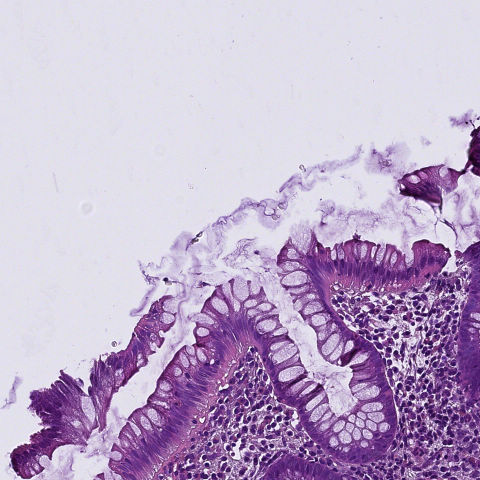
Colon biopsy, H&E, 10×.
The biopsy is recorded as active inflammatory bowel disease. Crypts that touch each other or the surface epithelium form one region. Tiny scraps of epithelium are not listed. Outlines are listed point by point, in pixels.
Epithelium:
(478, 126) (470, 134) (471, 140) (469, 143) (467, 151) (468, 160) (466, 165) (466, 170) (479, 177) (479, 126)
(449, 252) (427, 240) (404, 251) (391, 243) (358, 237) (332, 246) (316, 237) (304, 245) (289, 241) (280, 251) (276, 264) (281, 286) (314, 331) (318, 352) (328, 363) (350, 370) (348, 386) (355, 403) (343, 414) (331, 407) (327, 390) (309, 375) (298, 345) (266, 293) (251, 291) (242, 297) (232, 286) (217, 286) (196, 318) (194, 341) (174, 355) (146, 403) (129, 417) (112, 446) (107, 469) (95, 479) (149, 479) (183, 443) (211, 405) (229, 365) (247, 346) (258, 349) (277, 396) (297, 411) (323, 450) (350, 464) (380, 459) (398, 427) (386, 367) (377, 349) (331, 305) (332, 287) (399, 294) (426, 284) (446, 266)
(464, 172) (443, 164) (424, 167) (402, 178) (402, 192) (432, 207) (439, 205) (457, 187)
(479, 232) (477, 240) (463, 254) (470, 268) (467, 302) (461, 314) (458, 332) (458, 364) (462, 385) (473, 400) (479, 398)
(173, 296) (165, 295) (142, 317) (127, 352) (115, 352) (94, 364) (87, 386) (83, 379) (67, 374) (33, 395) (32, 407) (41, 421) (41, 429) (12, 453) (11, 467) (17, 475) (30, 479) (46, 469) (44, 462) (50, 461) (56, 450) (83, 444) (105, 425) (113, 396) (148, 363) (175, 326) (178, 315) (173, 308)
(262, 479) (358, 479) (296, 456) (279, 460)
Epithelium makes up about 45% of the tissue, in 6 regions, 5 cut by the border.